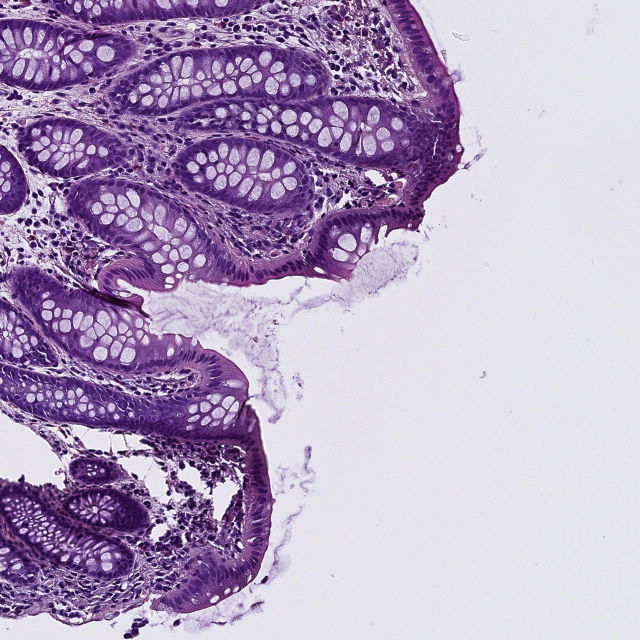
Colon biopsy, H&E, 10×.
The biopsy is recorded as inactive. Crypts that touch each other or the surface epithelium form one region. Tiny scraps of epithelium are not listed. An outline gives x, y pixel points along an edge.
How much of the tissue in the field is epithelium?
About 55%.
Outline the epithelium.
(0, 83) (36, 93) (67, 89) (123, 66) (135, 48) (117, 33) (71, 30) (28, 18) (3, 19)
(411, 0) (378, 1) (425, 93) (412, 112) (376, 97) (324, 96) (331, 77) (319, 59) (271, 44) (179, 50) (121, 78) (109, 94) (137, 117) (189, 109) (206, 130) (227, 133) (190, 146) (173, 168) (190, 190) (253, 214) (301, 211) (313, 193) (304, 165) (272, 140) (360, 168) (394, 169) (405, 178) (399, 203) (334, 213) (316, 227) (309, 244) (289, 255) (240, 258) (181, 203) (139, 183) (95, 178) (128, 154) (110, 132) (51, 117) (31, 123) (19, 137) (20, 150) (43, 174) (86, 178) (68, 193) (71, 214) (127, 254) (96, 287) (71, 289) (36, 267) (10, 274) (13, 297) (32, 317) (0, 298) (0, 398) (50, 422) (240, 450) (246, 514) (239, 544) (224, 557) (203, 556) (176, 591) (151, 600) (155, 611) (204, 609) (250, 583) (268, 547) (275, 501) (244, 373) (189, 337) (153, 333) (144, 299) (117, 280) (160, 293) (183, 283) (247, 288) (286, 277) (338, 281) (351, 276) (383, 227) (384, 236) (415, 232) (425, 202) (458, 170) (464, 149) (455, 82); excluding (17, 365) (44, 362) (53, 353) (48, 343) (50, 340) (70, 356) (101, 370) (139, 375) (192, 369) (198, 374) (199, 381) (196, 386) (180, 395) (146, 399) (106, 386) (98, 386) (76, 377) (58, 377) (18, 368)
(41, 0) (74, 20) (96, 26) (218, 19) (275, 0)
(0, 144) (0, 216) (17, 212) (22, 207) (29, 185) (14, 155)
(148, 515) (130, 496) (101, 487) (119, 475) (114, 466) (93, 454) (70, 465) (71, 475) (90, 487) (74, 492) (58, 506) (23, 484) (10, 484) (0, 491) (0, 577) (22, 588) (36, 582) (39, 571) (25, 548) (57, 567) (107, 582) (130, 572) (134, 555) (107, 533) (136, 532) (148, 524)